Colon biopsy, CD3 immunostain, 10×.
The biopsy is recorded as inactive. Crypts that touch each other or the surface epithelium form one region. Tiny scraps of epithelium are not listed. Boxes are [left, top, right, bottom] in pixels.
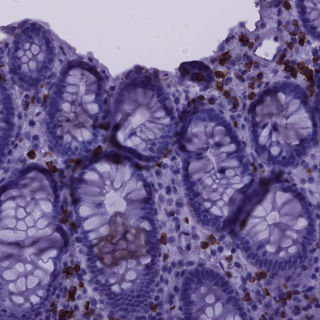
Epithelium:
[0, 74, 16, 172]
[8, 22, 56, 91]
[42, 59, 316, 319]
[247, 75, 319, 168]
[296, 0, 319, 41]
[0, 164, 70, 319]
[179, 267, 251, 319]
Epithelium makes up about 65% of the tissue, in 7 regions, 6 cut by the border.